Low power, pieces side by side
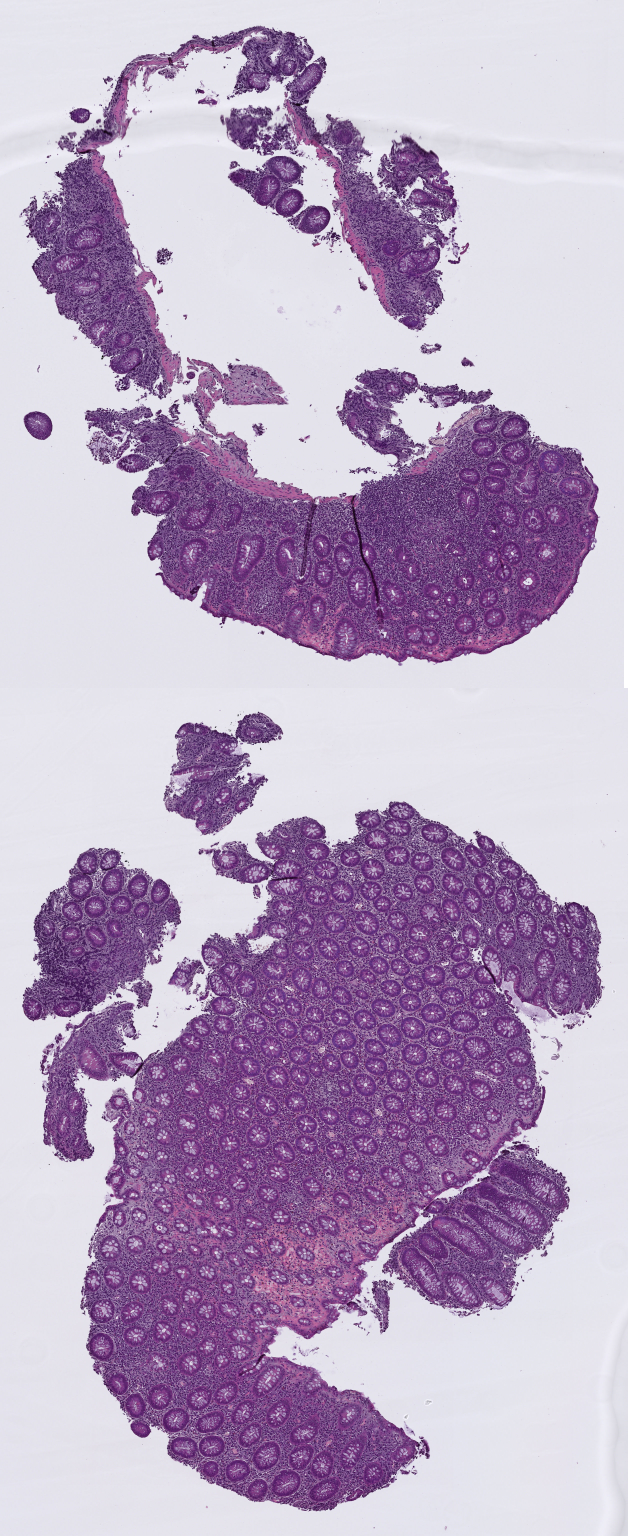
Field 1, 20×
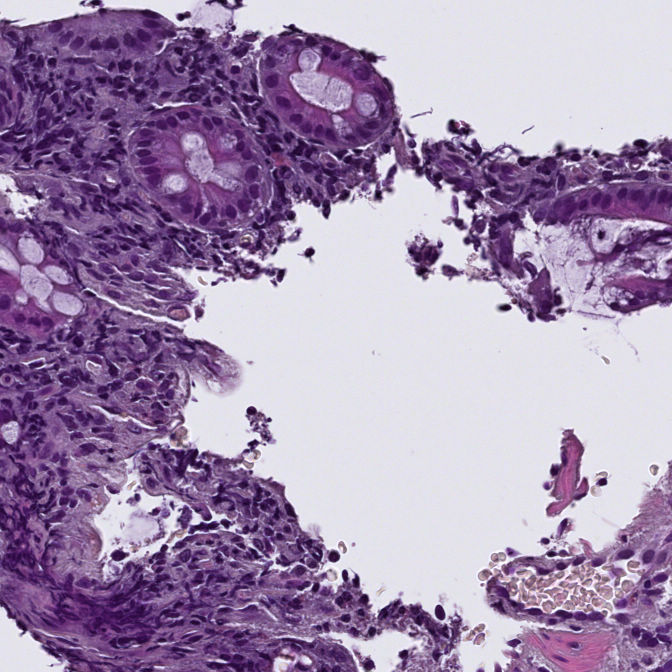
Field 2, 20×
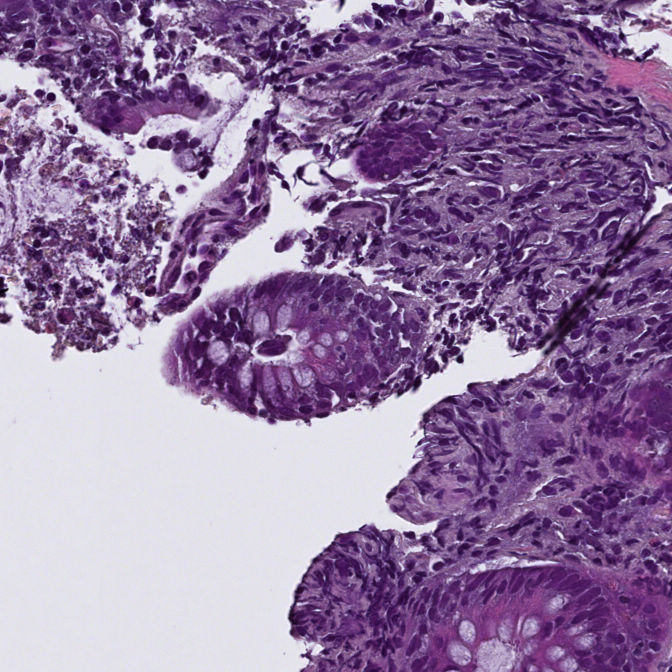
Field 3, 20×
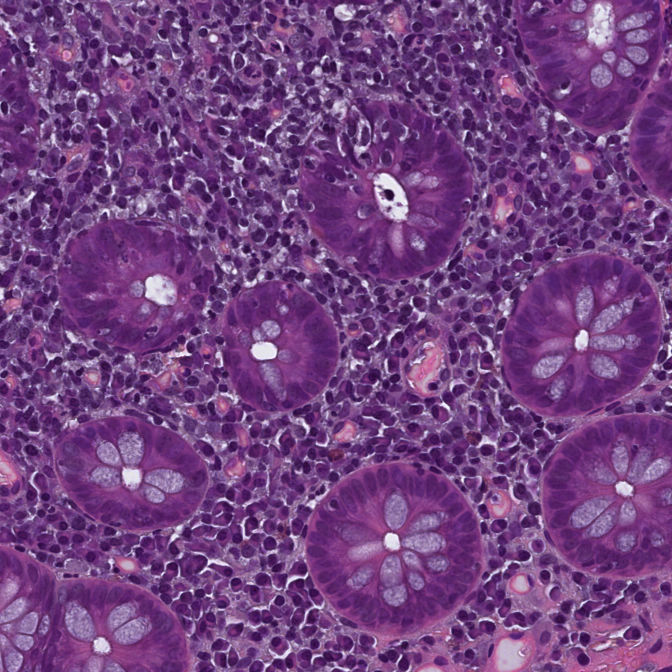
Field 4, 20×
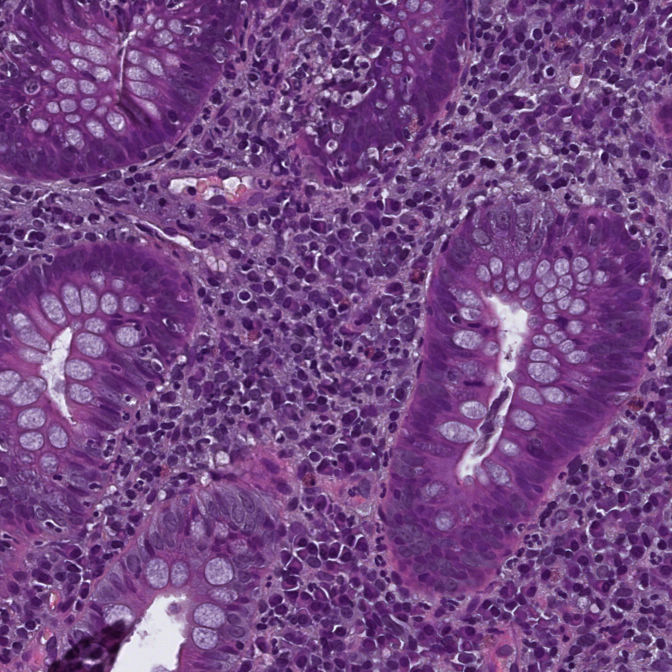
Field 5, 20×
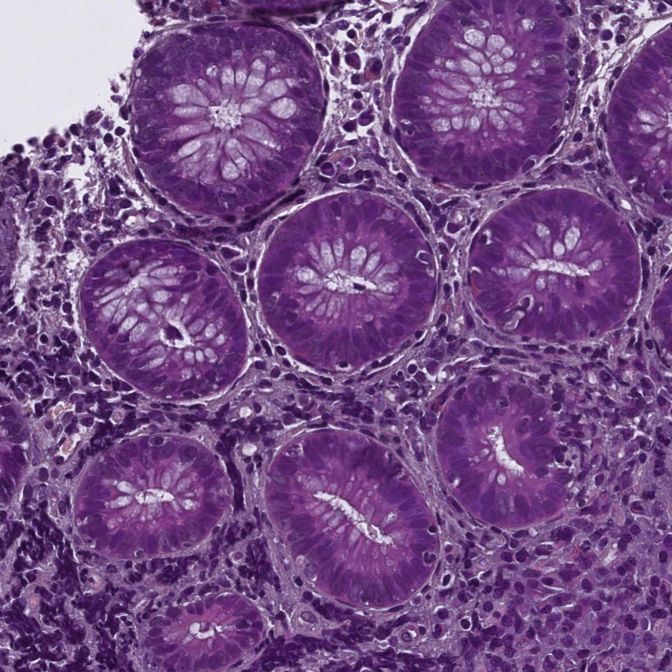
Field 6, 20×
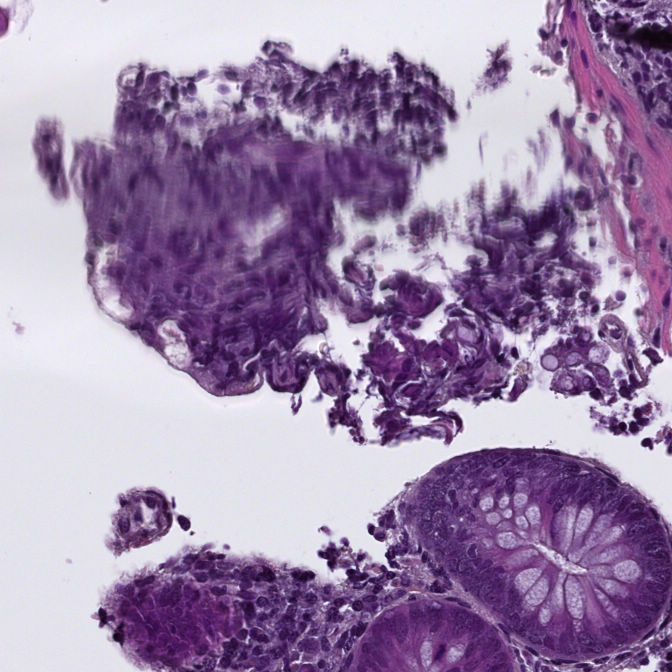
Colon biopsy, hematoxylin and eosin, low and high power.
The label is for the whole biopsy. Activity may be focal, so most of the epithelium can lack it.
Inflammatory bowel disease, active.